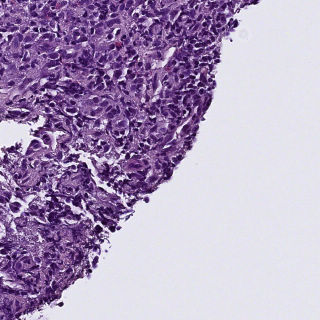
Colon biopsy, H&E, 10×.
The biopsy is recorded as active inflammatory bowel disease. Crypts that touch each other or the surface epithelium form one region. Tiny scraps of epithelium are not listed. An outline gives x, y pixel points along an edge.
There is no epithelium in this field.